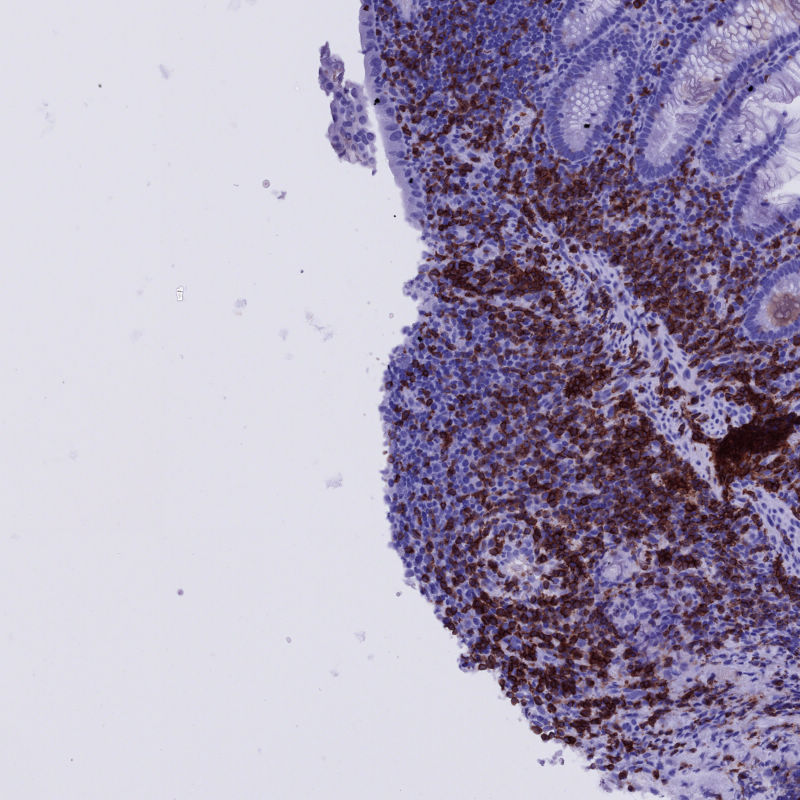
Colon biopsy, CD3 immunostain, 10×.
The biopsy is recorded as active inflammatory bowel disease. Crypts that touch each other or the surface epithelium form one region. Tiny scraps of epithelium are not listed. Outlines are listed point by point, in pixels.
Epithelium:
(360, 0) (359, 35) (364, 68) (363, 84) (345, 81) (343, 60) (333, 58) (326, 43) (320, 49) (322, 64) (318, 71) (320, 85) (327, 94) (333, 94) (329, 106) (331, 123) (327, 136) (340, 159) (373, 167) (375, 134) (366, 127) (369, 122) (366, 111) (368, 101) (378, 121) (378, 130) (389, 169) (400, 190) (404, 220) (419, 227) (426, 222) (427, 215) (424, 186) (412, 160) (402, 119) (388, 92) (387, 77) (383, 69) (381, 37) (374, 17) (374, 0)
(637, 0) (566, 0) (550, 27) (558, 54) (571, 63) (549, 93) (543, 121) (554, 150) (570, 163) (593, 155) (632, 94) (640, 51) (631, 33) (611, 30)
(799, 0) (722, 0) (681, 39) (634, 142) (641, 177) (657, 181) (680, 169) (736, 85) (799, 38)
(799, 45) (739, 91) (701, 152) (710, 176) (726, 179) (743, 173) (731, 225) (752, 245) (799, 222) (799, 192) (783, 190) (787, 183) (799, 181) (799, 115) (787, 109) (799, 97)
(799, 259) (765, 277) (752, 297) (743, 325) (755, 340) (773, 342) (799, 331)
Epithelium makes up about 15% of the tissue, in 5 regions, 5 cut by the border.